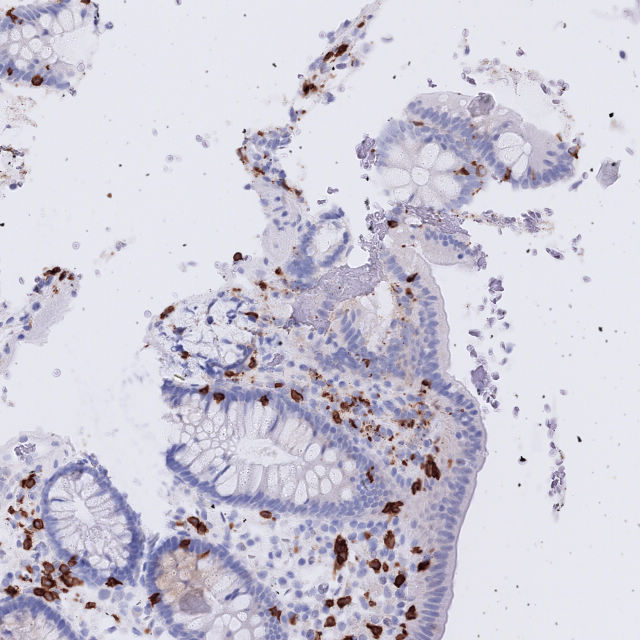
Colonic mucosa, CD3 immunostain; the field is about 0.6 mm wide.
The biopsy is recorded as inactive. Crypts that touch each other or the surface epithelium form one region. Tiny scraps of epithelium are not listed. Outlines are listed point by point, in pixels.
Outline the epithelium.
95,8 87,2 48,0 13,5 2,10 0,93 5,82 16,87 44,88 75,95 77,90 69,79 77,73 84,76 85,70 92,65 83,61 75,65 66,62 53,44 56,35 62,38 65,33 95,20
485,92 421,93 406,105 405,118 391,120 374,140 368,159 376,171 398,169 409,176 383,191 390,196 411,188 405,199 389,200 378,248 386,274 403,291 404,305 383,326 377,306 338,297 323,346 310,349 325,372 398,380 431,397 445,420 439,474 410,480 362,448 342,424 284,390 197,386 168,378 160,387 180,425 165,464 198,493 262,516 398,520 413,549 415,576 408,624 395,639 443,638 460,532 489,454 484,412 448,373 450,326 432,266 483,268 486,255 461,226 461,208 485,189 488,178 514,190 549,187 573,178 579,157 562,134 524,122; excluding 236,448 241,439 247,437 248,433 254,429 255,439 269,439 272,445 294,458 290,461 272,463 268,465 252,461 247,463 245,459 238,457
339,206 306,223 285,265 286,273 300,292 320,286 351,250 352,234 345,212
168,304 162,318 163,333 187,358 199,362 208,372 220,374 244,367 260,333 259,317 245,294 209,290
60,468 40,492 40,521 53,550 89,586 130,582 144,548 138,515 101,468 80,462
0,606 0,639 82,639 63,616 40,599 21,596
148,558 145,585 175,639 288,639 284,606 221,544 173,536
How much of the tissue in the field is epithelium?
About 55%.